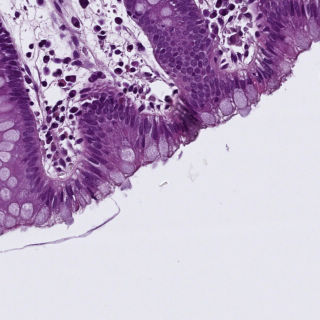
Colon biopsy, H&E, 10×.
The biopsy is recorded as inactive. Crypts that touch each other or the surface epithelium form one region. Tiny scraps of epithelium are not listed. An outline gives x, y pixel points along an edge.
Epithelium makes up about 60% of the tissue, in 1 region, 1 cut by the border.
Epithelium:
319,0 252,0 258,42 250,61 235,69 220,62 194,0 123,0 176,85 177,98 166,113 147,113 106,83 83,88 81,149 65,178 49,176 21,57 0,15 0,235 70,224 142,167 165,161 202,130 277,90 299,56 319,41